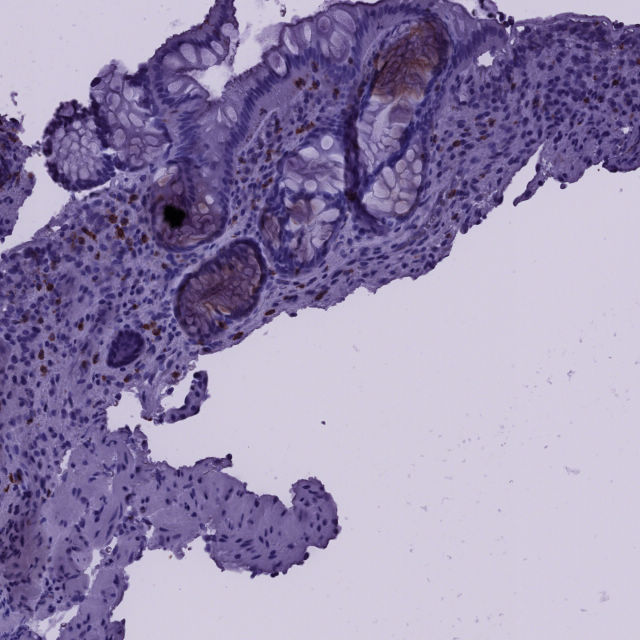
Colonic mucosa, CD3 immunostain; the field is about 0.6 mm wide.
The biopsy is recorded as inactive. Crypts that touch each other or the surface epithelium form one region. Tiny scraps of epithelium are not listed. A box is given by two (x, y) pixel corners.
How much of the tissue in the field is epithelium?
About 35%.
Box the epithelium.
(42, 0)-(513, 276)
(174, 239)-(266, 341)
(107, 329)-(144, 368)